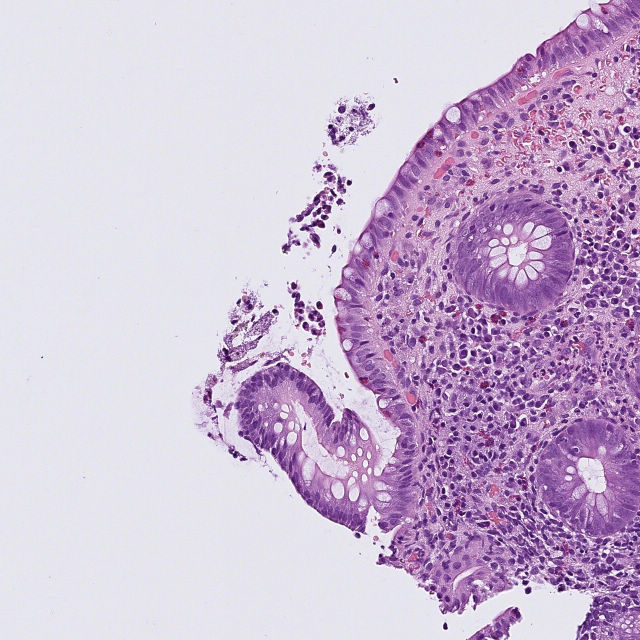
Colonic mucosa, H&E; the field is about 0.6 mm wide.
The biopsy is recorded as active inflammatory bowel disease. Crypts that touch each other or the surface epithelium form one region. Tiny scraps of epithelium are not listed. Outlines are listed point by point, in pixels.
Epithelium:
(639, 0) (610, 0) (597, 11) (586, 10) (582, 14) (584, 25) (576, 19) (534, 53) (522, 55) (499, 79) (448, 108) (415, 146) (377, 201) (350, 252) (333, 298) (335, 324) (345, 356) (358, 381) (375, 396) (379, 412) (398, 432) (394, 450) (383, 467) (383, 452) (368, 425) (350, 409) (344, 410) (337, 420) (320, 387) (301, 371) (287, 364) (263, 369) (239, 390) (234, 408) (242, 436) (271, 455) (308, 505) (325, 518) (355, 531) (366, 530) (371, 508) (382, 531) (399, 528) (391, 542) (391, 553) (379, 558) (381, 565) (405, 568) (402, 550) (416, 520) (420, 452) (415, 420) (393, 379) (388, 357) (370, 331) (376, 264) (387, 248) (396, 247) (396, 229) (451, 143) (464, 132) (500, 116) (536, 76) (583, 63) (637, 26); excluding (297, 405) (302, 408) (304, 413) (311, 420) (311, 424) (316, 436) (328, 454) (347, 465) (349, 470) (345, 475) (340, 476) (337, 474) (329, 474) (315, 462) (312, 465) (310, 473) (308, 475) (306, 474) (306, 464) (310, 457) (304, 449) (302, 433) (307, 429) (307, 427) (299, 420) (295, 409)
(504, 195) (460, 227) (454, 274) (463, 289) (480, 300) (534, 313) (558, 300) (567, 287) (574, 239) (563, 216) (546, 202) (525, 194)
(581, 420) (566, 428) (541, 456) (537, 485) (554, 514) (577, 531) (606, 537) (638, 513) (639, 457) (619, 428); excluding (580, 459) (598, 460) (601, 463) (606, 485) (604, 491) (595, 492) (587, 486) (579, 472) (578, 463)
(487, 535) (463, 539) (422, 583) (423, 589) (438, 599) (443, 615) (462, 613) (470, 601) (474, 611) (484, 601) (512, 587) (507, 559)
(520, 610) (517, 607) (509, 607) (498, 615) (491, 623) (477, 631) (468, 639) (507, 638) (509, 636) (510, 627) (515, 623) (520, 622) (522, 619)
(575, 637) (639, 639) (639, 605) (614, 603) (611, 599) (596, 596) (584, 620) (577, 626)
Epithelium makes up about 35% of the tissue, in 6 regions, 4 cut by the border.